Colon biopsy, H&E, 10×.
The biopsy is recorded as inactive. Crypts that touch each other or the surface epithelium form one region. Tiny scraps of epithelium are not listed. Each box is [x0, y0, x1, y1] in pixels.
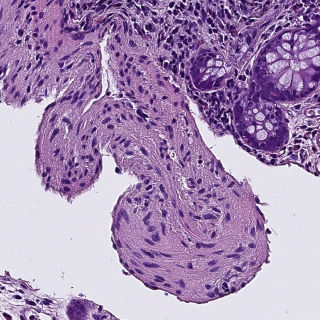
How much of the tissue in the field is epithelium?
About 10%.
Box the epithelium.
[189, 48, 230, 92]
[233, 15, 319, 153]
[66, 298, 89, 319]